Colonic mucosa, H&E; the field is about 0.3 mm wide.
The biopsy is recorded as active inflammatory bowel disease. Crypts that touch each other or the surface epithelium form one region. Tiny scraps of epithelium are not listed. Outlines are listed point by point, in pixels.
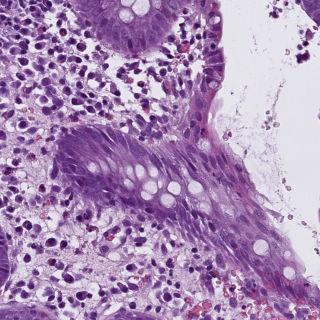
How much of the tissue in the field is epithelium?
About 35%.
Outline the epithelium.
72,0 78,24 128,58 160,52 180,15 194,10 205,21 204,65 175,138 162,145 145,145 110,125 66,133 53,166 64,189 101,209 143,211 212,251 217,272 257,276 280,297 319,309 319,286 271,222 243,162 214,129 227,61 217,0
0,223 0,293 11,271 10,250 4,230
0,310 0,319 56,319 35,306 15,305